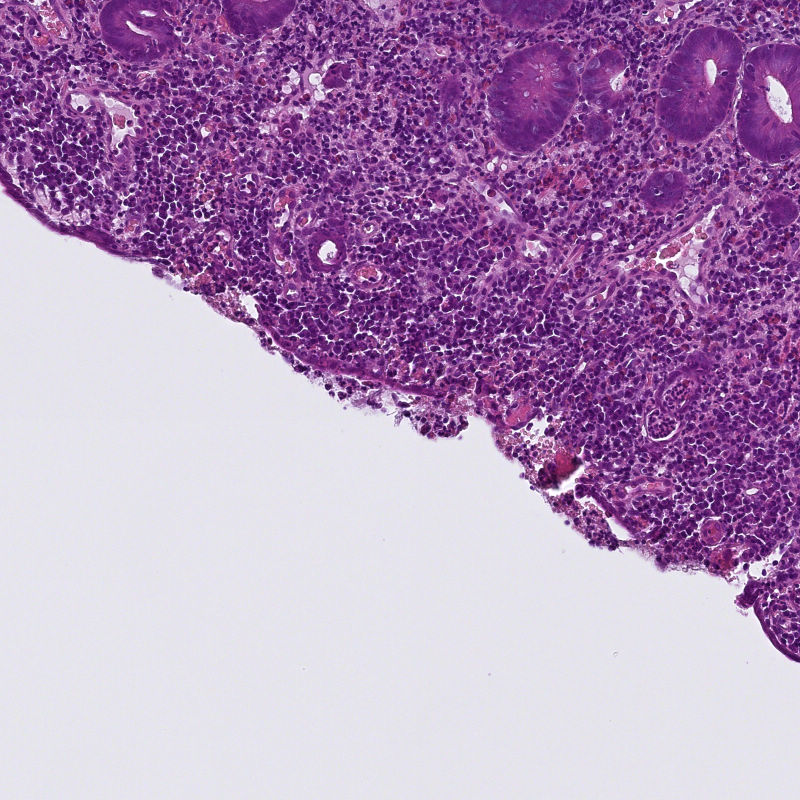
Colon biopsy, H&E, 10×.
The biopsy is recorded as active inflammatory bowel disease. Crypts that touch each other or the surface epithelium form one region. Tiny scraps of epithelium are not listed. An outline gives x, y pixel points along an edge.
Epithelium:
100,15 104,40 128,61 149,63 175,48 177,37 168,14 172,0 112,0
221,0 223,17 232,31 252,37 276,28 291,13 296,0
348,66 340,62 332,65 322,78 322,83 328,89 344,86 348,82 351,75 351,70
454,75 450,75 445,79 440,92 440,102 448,109 452,108 461,99 464,93 460,78
492,14 507,23 538,28 554,21 573,0 483,0
621,54 608,49 593,57 579,83 571,53 555,42 539,43 511,55 489,91 493,129 499,141 515,152 532,152 562,128 580,91 603,111 623,108 634,94 628,84 616,86 627,64
603,115 593,116 584,125 583,136 585,140 592,145 603,143 612,131 613,127 611,122
693,32 661,82 658,116 664,130 690,144 705,139 738,98 738,136 751,154 770,163 798,154 799,48 780,43 758,48 740,79 740,41 719,27; excluding 770,77 777,81 785,89 788,95 787,103 791,109 791,119 789,121 785,122 771,106 771,100 769,96
0,159 0,182 5,188 5,192 17,204 24,208 32,217 50,230 64,236 77,237 93,243 97,247 107,251 110,254 120,257 168,257 170,255 169,252 164,249 129,251 112,236 92,225 71,227 61,222 57,223 53,221 14,183 12,177 3,166
342,219 331,218 309,241 309,261 319,271 325,273 334,271 341,266 346,257 347,237 351,229
683,175 675,171 655,173 641,190 642,200 645,204 656,210 666,210 680,203 687,190 687,183
780,196 775,199 768,206 771,221 778,226 784,226 796,218 798,209 790,199
254,306 258,313 257,320 261,327 268,333 270,338 286,351 292,353 309,365 327,369 337,374 346,374 364,380 370,380 402,394 418,394 437,399 443,399 447,395 446,391 440,387 428,387 421,384 396,381 380,373 371,371 364,366 343,364 334,358 306,351 281,336 264,315 262,310 256,304
703,351 692,351 686,362 654,393 641,424 642,433 650,443 670,443 685,431 689,412 700,394 710,364 708,355
576,484 574,489 577,498 579,499 584,496 587,498 592,497 604,511 606,517 611,517 617,524 628,531 632,536 636,537 639,534 635,525 625,519 590,484
749,579 746,582 741,594 735,598 734,602 744,609 752,606 753,611 759,620 764,633 772,644 790,660 799,663 799,656 790,652 782,646 774,637 772,631 765,621 761,604 762,596 765,590 763,586 754,579
Epithelium makes up about 15% of the tissue, in 16 regions, 7 cut by the border.